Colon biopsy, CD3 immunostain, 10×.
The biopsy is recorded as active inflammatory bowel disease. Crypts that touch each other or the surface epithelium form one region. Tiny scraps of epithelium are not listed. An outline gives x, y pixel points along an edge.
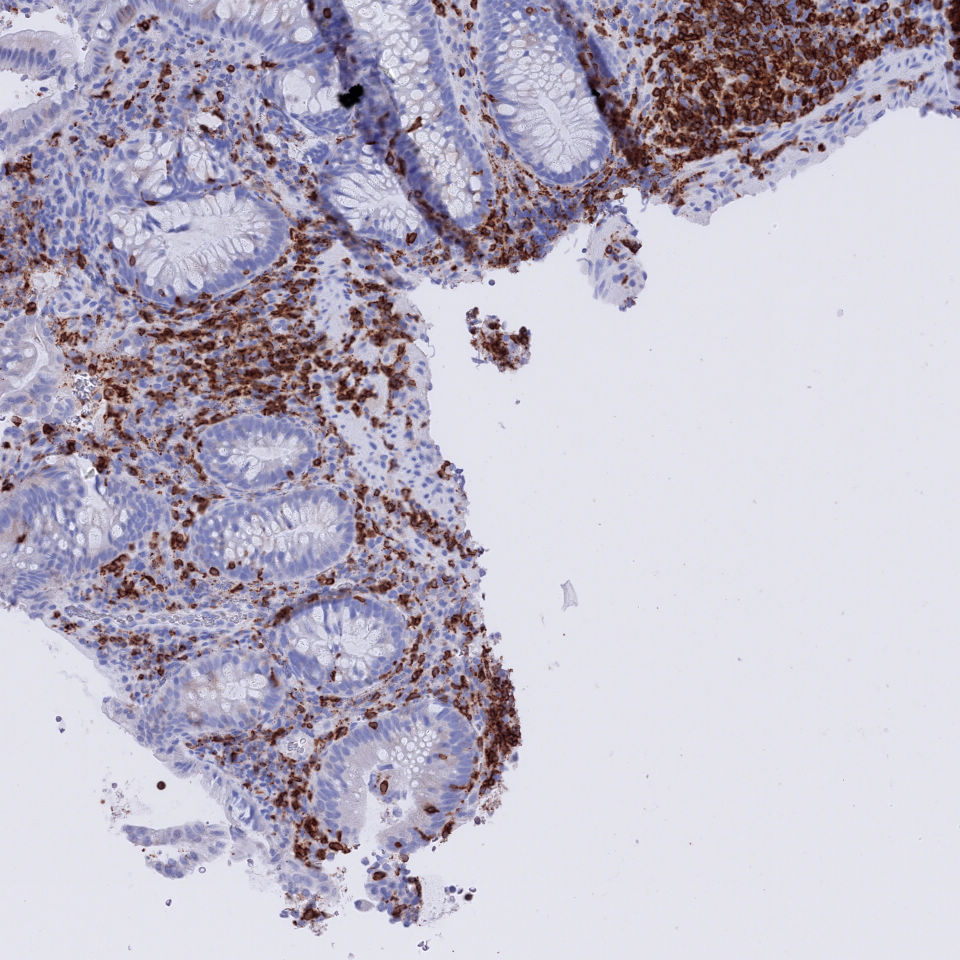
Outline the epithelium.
0,37 0,72 45,85 42,98 0,113 4,153 90,100 119,35 154,13 253,45 276,62 260,83 271,103 317,137 347,135 318,160 315,195 349,240 411,251 483,223 495,206 496,178 458,102 431,0 52,0 77,24 82,61 52,30
173,112 111,158 102,238 127,286 195,309 272,265 289,223 281,205 239,178 224,130
482,0 480,68 503,136 540,178 592,178 609,152 605,51 538,0
26,315 0,335 0,411 44,418 65,369 63,359 48,344 51,333 46,322 36,315
165,501 126,478 84,474 68,457 37,465 0,504 1,597 41,619 58,588 149,535 172,534 175,520
354,511 341,491 329,487 226,506 201,520 192,553 214,573 241,581 299,579 349,551
200,441 200,456 207,470 243,489 300,479 316,454 316,443 309,433 287,421 245,417 216,425
301,598 284,610 279,645 311,687 333,695 361,692 406,656 407,625 391,604 349,592
264,654 225,650 190,663 155,702 146,706 109,695 101,701 102,713 141,747 149,749 176,777 200,775 202,788 222,807 225,823 197,820 162,829 133,824 122,827 126,839 135,847 171,846 178,851 176,858 168,856 163,861 153,856 148,862 149,868 165,878 182,879 196,867 202,867 203,862 211,862 225,853 230,840 232,854 240,860 251,859 256,850 265,847 252,837 267,830 254,800 220,770 189,756 179,744 179,739 191,731 249,731 280,706 284,696 282,670
448,698 406,704 330,748 313,806 319,832 345,848 360,843 369,793 390,809 412,800 406,817 378,836 381,848 399,859 427,847 450,825 473,788 480,756 476,731
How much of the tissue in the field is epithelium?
About 40%.